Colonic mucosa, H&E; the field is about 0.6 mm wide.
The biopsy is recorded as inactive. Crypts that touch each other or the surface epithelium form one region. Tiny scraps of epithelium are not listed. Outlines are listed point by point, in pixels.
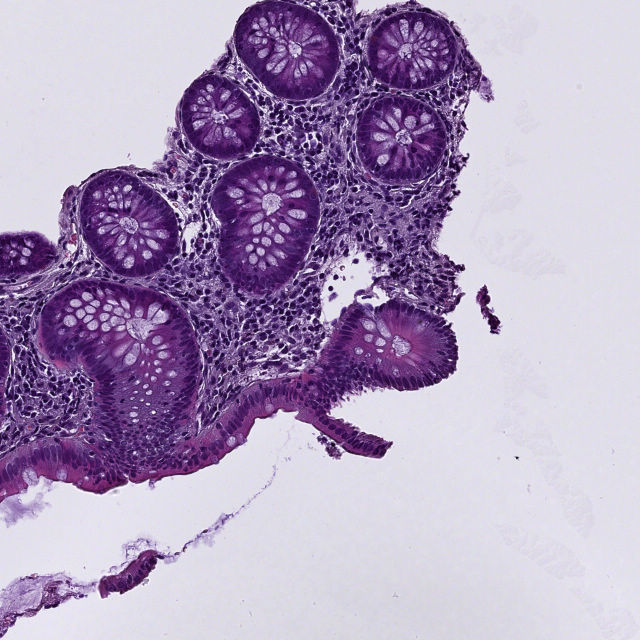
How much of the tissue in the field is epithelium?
About 50%.
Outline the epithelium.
199,78 180,104 183,130 190,142 204,154 223,160 251,150 262,130 256,107 231,80 218,75
249,8 234,31 245,65 282,98 306,100 322,93 340,66 340,45 330,26 288,1 266,0
381,98 357,124 359,157 382,181 420,180 437,167 448,141 444,123 431,107 407,96
405,12 384,21 371,35 369,68 383,83 415,91 446,79 455,68 459,47 442,19
56,249 35,232 0,234 0,277 19,279 48,268 56,258
108,170 84,191 79,210 84,239 119,275 140,278 155,273 177,252 177,217 169,204 139,179
271,155 233,168 213,194 220,264 252,294 281,288 303,266 321,209 302,168
0,326 0,429 5,418 7,409 5,400 5,388 12,353 8,339
0,504 41,480 100,495 189,475 244,445 257,419 279,411 352,454 380,459 390,443 332,410 364,389 409,392 439,383 456,367 457,339 444,319 408,301 355,303 311,368 260,381 212,428 192,436 202,360 187,315 150,289 78,281 45,307 38,338 51,361 81,367 93,381 90,435 47,439 5,458
158,553 154,550 143,552 119,573 105,577 98,586 101,595 122,594 138,586 155,568